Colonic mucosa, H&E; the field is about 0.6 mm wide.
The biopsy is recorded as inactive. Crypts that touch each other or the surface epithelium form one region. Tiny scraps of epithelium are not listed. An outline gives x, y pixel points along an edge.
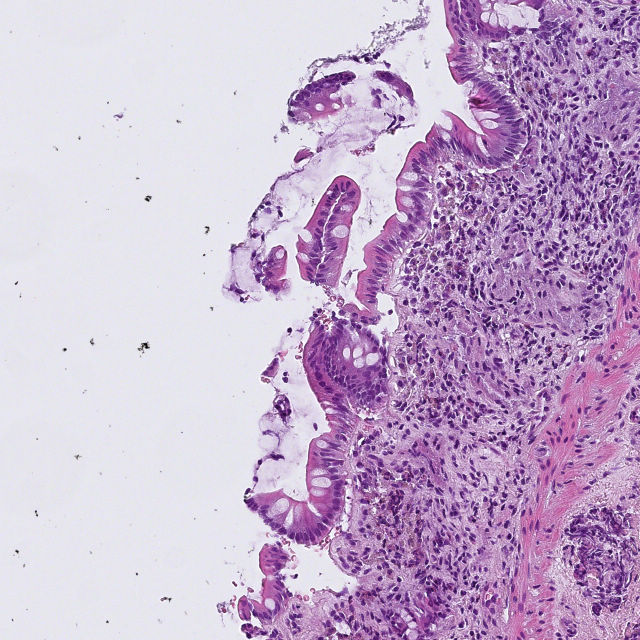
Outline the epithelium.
556,0 443,0 452,38 448,66 456,83 467,90 481,131 449,113 449,128 435,125 415,144 396,179 396,211 364,248 365,267 358,274 354,293 362,307 344,304 329,326 311,320 314,329 302,350 303,366 329,430 310,443 307,496 295,499 276,491 246,500 252,512 292,542 315,545 339,521 346,502 347,453 361,414 379,409 392,394 388,354 370,326 377,325 382,316 377,294 388,290 397,262 428,219 437,170 463,162 502,173 526,140 528,129 519,109 482,65 478,45 555,28 570,17; excluding 495,5 500,4 502,6 522,7 535,10 538,12 537,20 539,25 537,27 531,27 526,23 522,26 517,24 510,25 507,17 499,13 495,9
355,75 344,71 311,80 288,101 290,121 308,124 335,115 344,107 343,88 354,81
374,74 376,79 392,87 398,96 405,98 411,104 414,102 414,94 411,87 394,73 389,71 378,71
281,246 275,246 263,260 256,252 250,258 251,269 256,283 261,285 267,292 275,295 285,290 287,286 284,274 287,268 288,254
345,176 335,179 319,201 305,227 310,239 300,236 296,244 296,261 302,278 329,289 338,283 353,215 362,195 358,185
280,542 266,544 259,553 259,567 263,578 258,595 256,597 244,596 238,604 240,614 248,621 241,629 249,638 253,634 268,635 267,639 283,639 281,633 277,630 268,633 266,630 259,629 256,626 253,627 248,622 256,619 265,624 271,623 280,617 288,607 291,595 285,584 286,575 281,570 286,568 290,558
435,597 424,597 396,608 389,617 392,630 401,639 434,639 445,623 443,606
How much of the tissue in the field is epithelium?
About 20%.